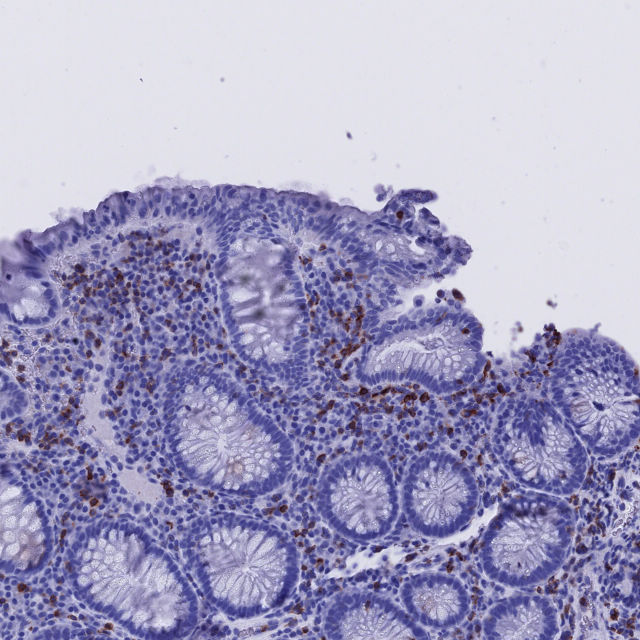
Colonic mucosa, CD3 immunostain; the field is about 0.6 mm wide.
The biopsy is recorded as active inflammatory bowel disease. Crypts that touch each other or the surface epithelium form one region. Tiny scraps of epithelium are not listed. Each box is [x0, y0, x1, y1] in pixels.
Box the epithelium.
[0, 183, 486, 393]
[0, 368, 30, 422]
[163, 365, 294, 497]
[493, 330, 639, 494]
[0, 461, 53, 576]
[316, 455, 398, 542]
[403, 451, 479, 538]
[481, 495, 577, 587]
[31, 626, 116, 639]
[65, 521, 198, 639]
[182, 514, 299, 619]
[324, 573, 471, 639]
[484, 595, 558, 639]
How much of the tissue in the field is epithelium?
About 50%.